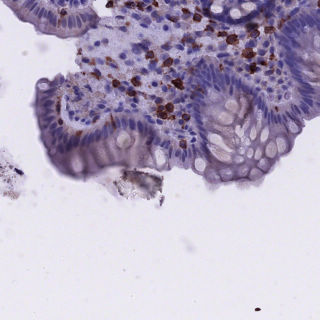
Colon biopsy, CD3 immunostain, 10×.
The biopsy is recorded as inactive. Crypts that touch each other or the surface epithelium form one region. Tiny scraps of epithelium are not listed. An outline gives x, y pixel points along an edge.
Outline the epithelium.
(0, 0) (20, 22) (31, 25) (38, 35) (63, 41) (78, 40) (87, 45) (90, 35) (102, 27) (101, 16) (91, 8) (68, 10) (56, 8) (45, 0)
(319, 15) (295, 14) (277, 37) (293, 81) (287, 103) (272, 104) (230, 68) (200, 59) (185, 75) (196, 143) (186, 143) (131, 115) (77, 129) (64, 117) (57, 82) (43, 78) (33, 100) (43, 150) (58, 171) (75, 180) (112, 167) (158, 173) (179, 168) (211, 185) (259, 186) (293, 150) (306, 123) (319, 116)
(200, 0) (208, 17) (231, 26) (243, 26) (263, 17) (275, 3) (275, 0)
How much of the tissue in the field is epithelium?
About 50%.